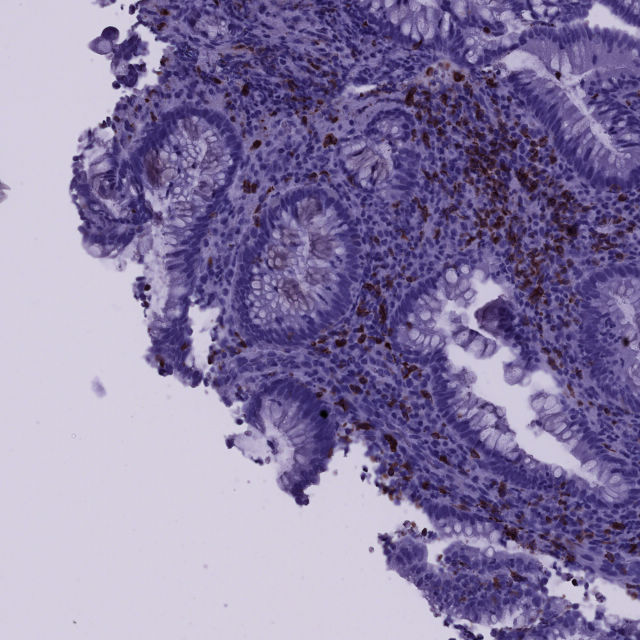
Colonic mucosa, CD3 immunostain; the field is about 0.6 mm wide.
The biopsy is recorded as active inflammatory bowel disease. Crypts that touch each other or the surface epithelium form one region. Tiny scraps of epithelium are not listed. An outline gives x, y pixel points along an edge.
Epithelium:
188,102 164,115 132,154 91,129 73,162 68,195 81,222 80,244 92,258 116,259 160,226 165,294 151,315 142,360 195,389 204,368 191,349 193,286 244,147 224,114
380,108 340,139 334,158 350,183 388,207 403,207 420,174 413,118 399,107
338,0 383,38 460,67 511,59 514,100 599,190 639,186 639,119 619,99 639,87 639,39 569,24 599,3 639,27 639,0
324,188 292,190 271,205 239,256 237,325 258,349 299,350 352,303 361,234 350,210
407,294 388,329 392,347 398,353 412,354 430,370 437,409 455,433 483,457 494,475 525,489 572,497 611,513 639,504 637,472 605,447 569,399 564,367 558,358 510,346 511,357 504,371 516,386 529,385 538,373 551,379 549,389 532,388 528,404 535,424 579,464 577,469 544,462 528,453 504,412 480,397 466,369 450,360 451,346 477,359 490,359 502,349 472,328 464,314 448,310 450,303 468,309 477,302 477,285 488,283 493,276 485,254 470,251 457,256
280,378 253,394 245,418 258,431 276,430 289,444 290,463 276,475 275,482 280,491 301,505 308,502 304,491 317,482 328,465 336,429 331,410 318,393 297,380
618,264 579,287 586,345 574,358 608,399 639,413 639,268
406,495 447,536 448,564 506,576 514,584 507,593 469,594 429,561 422,545 409,539 398,543 389,557 393,568 448,617 483,625 510,621 499,639 639,639 637,620 611,621 604,607 596,607 589,619 582,610 550,596 538,562 515,549 512,531 495,517 432,502 418,489
Epithelium makes up about 45% of the tissue, in 8 regions, 4 cut by the border.